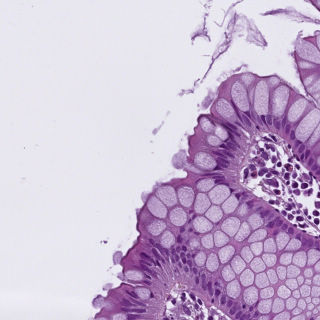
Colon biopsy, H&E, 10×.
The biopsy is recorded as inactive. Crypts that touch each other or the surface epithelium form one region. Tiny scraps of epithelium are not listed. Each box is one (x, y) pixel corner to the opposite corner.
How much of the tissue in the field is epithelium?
About 70%.
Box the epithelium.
(93, 31) to (319, 319)